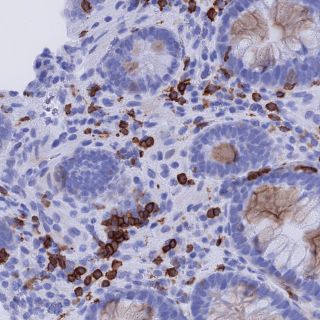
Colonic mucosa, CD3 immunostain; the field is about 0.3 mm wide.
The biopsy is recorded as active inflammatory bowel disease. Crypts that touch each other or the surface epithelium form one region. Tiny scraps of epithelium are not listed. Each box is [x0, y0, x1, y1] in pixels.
Epithelium makes up about 35% of the tissue, in 8 regions, 6 cut by the border.
Epithelium:
[65, 0, 105, 22]
[104, 26, 182, 94]
[189, 119, 319, 307]
[217, 0, 319, 90]
[0, 217, 14, 265]
[54, 148, 120, 199]
[84, 289, 187, 319]
[191, 273, 307, 319]